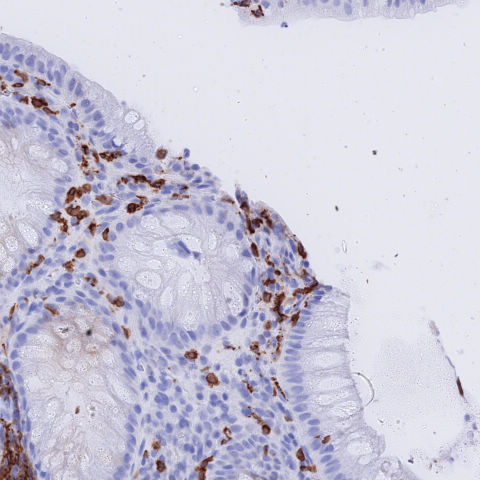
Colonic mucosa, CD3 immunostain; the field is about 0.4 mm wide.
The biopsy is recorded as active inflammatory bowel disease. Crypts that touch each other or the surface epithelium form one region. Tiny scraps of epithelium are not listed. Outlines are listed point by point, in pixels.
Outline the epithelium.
0,100 0,187 15,206 21,197 38,203 13,213 0,203 0,310 63,222 77,179 59,130 26,104
0,29 0,64 9,63 35,76 41,86 63,96 79,113 92,140 111,161 146,172 209,170 192,163 184,155 172,155 165,146 158,145 148,132 146,118 138,110 119,101 65,60 40,45
255,16 282,25 291,18 311,16 342,21 377,16 403,19 463,0 267,0
221,201 146,207 106,224 95,247 97,271 139,331 178,351 224,337 251,307 258,263 236,211; excluding 169,256 173,255 185,260 192,258 198,263 199,266 202,266 204,268 203,273 208,275 208,279 202,282 196,282 192,274 190,280 187,282 188,286 186,292 183,295 180,295 178,292 178,282 180,276 183,273 189,272 189,270 184,267 181,267 176,261 175,266 171,269 168,269 167,261 171,259
48,302 8,356 23,448 41,479 127,479 143,412 128,333 82,292
323,283 294,314 277,358 283,395 323,479 376,479 380,472 390,479 422,479 397,457 382,455 385,438 364,419 366,405 353,376 359,374 350,369 345,345 349,295
208,477 290,479 296,469 296,461 285,446 267,436 242,433 226,445 211,466
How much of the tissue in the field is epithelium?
About 60%.